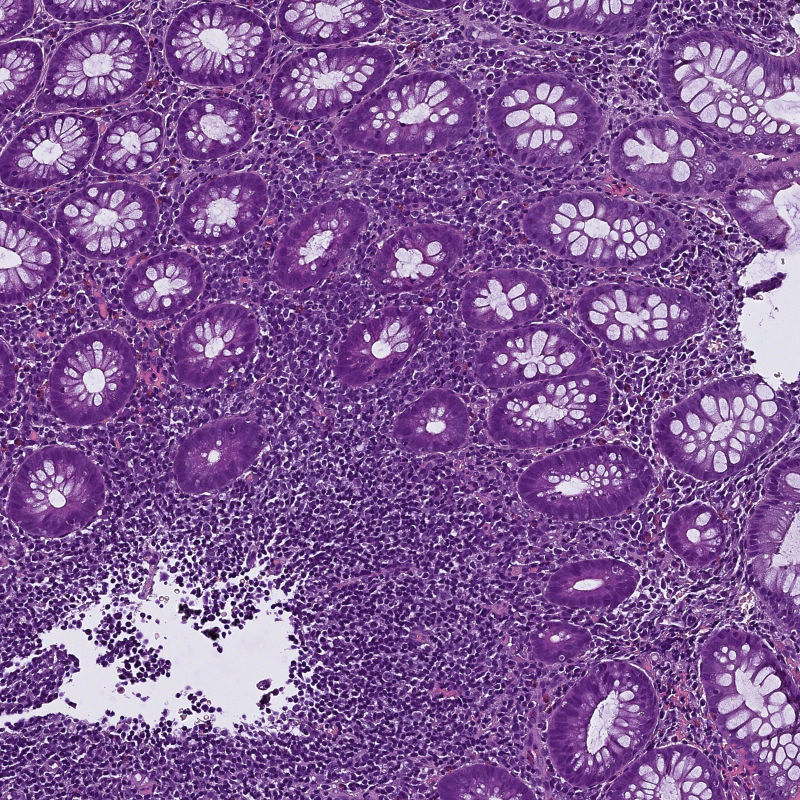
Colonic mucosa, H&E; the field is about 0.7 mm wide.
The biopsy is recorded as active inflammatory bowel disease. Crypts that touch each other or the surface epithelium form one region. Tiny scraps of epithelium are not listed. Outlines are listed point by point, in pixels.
Epithelium makes up about 40% of the tissue, in 38 regions, 14 cut by the border.
Epithelium:
163,120 151,111 115,118 101,135 95,120 79,114 46,117 6,149 0,177 11,188 34,191 70,180 88,164 124,176 148,171 164,147; excluding 44,141 50,141 58,144 62,151 55,160 49,163 41,162 33,155 33,152
35,0 0,0 0,126 32,94 43,71 44,57 35,43 3,43 31,19
140,33 125,24 106,24 70,37 49,64 36,108 40,112 99,108 131,96 146,79 151,63; excluding 85,62 87,60 90,60 93,56 109,56 110,70 107,72 88,75 85,71
43,0 53,16 66,22 101,19 123,9 133,0
189,7 166,36 165,55 175,73 192,84 230,87 250,79 269,52 272,35 266,22 225,2; excluding 203,31 206,30 223,31 230,42 227,51 223,54 218,51 213,51 207,48 203,44 200,38 200,35
251,111 226,97 199,99 178,122 177,142 181,151 194,160 215,159 239,151 249,141 255,128
284,0 281,30 313,47 287,61 273,80 270,96 280,115 294,121 329,117 382,83 393,65 387,49 342,46 380,24 383,11 376,0
476,102 452,76 423,71 388,83 344,119 337,135 361,150 426,153 466,135
397,0 408,6 429,11 450,8 462,0
507,82 489,103 488,120 517,162 558,169 576,163 597,142 604,120 580,86 556,74
511,0 519,13 540,26 557,31 580,31 602,36 630,32 641,25 649,16 655,0
672,39 659,72 678,117 630,126 611,151 613,168 648,193 722,197 752,237 785,250 791,230 775,198 799,186 799,126 767,104 799,84 799,43 775,56 719,30
0,210 0,247 15,253 21,261 16,266 0,268 0,305 21,304 52,286 61,257 52,236 37,223 16,212
140,185 107,182 81,188 59,207 58,229 78,252 96,261 114,261 136,251 152,236 159,217 156,200
195,258 182,251 171,251 140,265 124,285 122,297 126,308 137,318 154,322 193,303 204,281 203,269
260,177 237,173 211,179 197,189 178,219 185,237 200,246 214,246 244,235 260,220 267,203 267,187
357,201 337,198 319,206 284,236 275,258 276,280 283,287 310,287 347,257 366,222 365,210
461,237 438,224 401,230 377,255 372,282 385,295 425,293 453,266 462,249
524,220 526,234 539,246 572,263 607,270 658,262 684,235 681,223 666,211 585,191 554,195
0,340 0,407 2,407 13,393 17,381 17,371 10,352
117,334 84,334 62,351 49,381 49,398 65,421 77,426 101,422 121,408 132,392 137,364 130,346
243,307 215,306 193,318 182,329 173,349 179,379 197,387 207,386 249,360 258,328
420,312 392,306 358,323 340,346 337,377 357,386 398,371 426,340 427,327
473,277 461,304 464,318 482,331 504,331 477,355 477,376 495,390 518,387 493,408 492,437 540,449 593,429 607,412 611,387 573,333 558,324 531,323 546,303 545,283 518,269
578,303 582,321 614,349 634,353 670,347 700,330 708,312 706,305 687,291 626,282 598,285
783,391 756,374 720,379 660,418 657,443 677,468 698,479 716,482 734,476 790,426 793,414
65,447 39,450 12,483 8,512 32,534 51,538 70,533 90,521 104,500 105,489 94,464
261,429 240,418 232,418 202,428 188,437 175,458 178,484 183,490 194,494 226,486 245,472 260,453 264,444
463,403 448,391 427,393 398,418 395,434 404,447 418,452 454,451 465,442 470,425
655,473 629,447 602,444 537,462 522,476 519,490 527,504 546,515 587,521 636,504 650,491
692,505 683,508 670,520 667,539 687,563 702,567 715,561 725,551 728,530 714,510 705,505
797,456 783,460 769,474 763,498 749,521 745,548 749,585 766,605 770,617 799,635 799,562 775,564 799,512
586,630 565,620 548,621 532,634 532,650 537,658 550,664 571,661 582,655 590,644
638,575 629,564 617,559 586,559 560,569 551,578 547,596 555,604 569,608 612,608 635,590
723,629 701,652 711,717 761,799 799,799 799,689 759,637; excluding 738,671 744,673 747,677 746,679 747,682 757,689 754,696 760,707 759,710 754,710 747,705 747,698 745,694 741,693 738,690 737,686
438,788 442,799 536,799 522,781 492,765 477,764 449,774
625,661 597,665 568,694 549,725 553,762 574,785 588,788 607,781 652,736 659,713 655,691 644,673; excluding 614,694 615,708 611,715 610,724 606,728 607,736 603,744 596,751 591,752 588,747 591,719 599,705 611,694
725,797 719,772 701,752 688,745 651,750 637,758 607,795 607,799